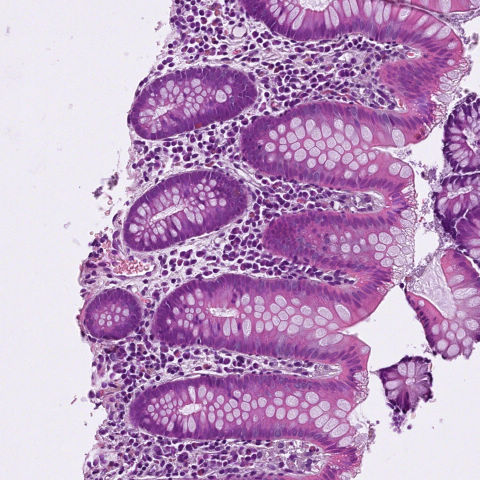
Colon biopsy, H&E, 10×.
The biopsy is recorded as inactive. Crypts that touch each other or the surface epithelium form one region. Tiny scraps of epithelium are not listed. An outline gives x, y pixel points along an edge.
Epithelium:
257,89 227,66 175,70 142,91 128,119 139,136 160,141 236,117 254,103
473,0 240,0 255,20 295,42 363,35 410,45 420,55 383,72 400,104 398,110 311,102 261,118 241,137 245,160 263,174 373,192 382,198 377,212 308,210 282,217 264,234 266,245 279,255 343,270 355,283 332,288 304,279 241,274 192,280 162,302 152,326 160,342 175,348 332,365 334,373 323,378 205,374 146,389 129,413 135,426 182,441 314,443 325,454 323,466 296,477 147,479 350,479 362,452 350,414 368,383 371,350 347,330 368,318 394,285 391,247 418,208 415,172 389,150 425,139 446,106 447,87 466,60 462,40 450,24 455,13 471,8
473,95 444,125 442,154 452,174 431,197 434,219 454,244 440,257 453,312 445,315 424,297 405,293 430,348 445,360 469,358 479,342 479,98
241,183 220,170 173,175 133,204 124,221 123,239 131,249 142,253 181,244 240,216 249,202
109,289 87,305 82,323 94,337 102,341 117,341 138,328 143,309 130,292
419,355 407,355 379,372 388,403 402,412 415,410 421,400 426,401 432,395 434,379 429,363
Epithelium makes up about 60% of the tissue, in 6 regions, 2 cut by the border.